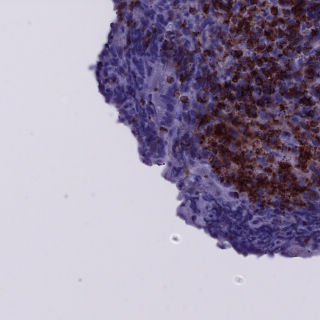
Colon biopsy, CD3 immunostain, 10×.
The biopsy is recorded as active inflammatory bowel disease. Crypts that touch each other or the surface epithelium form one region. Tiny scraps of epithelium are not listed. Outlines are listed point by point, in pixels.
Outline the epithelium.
There is no epithelium in this field.